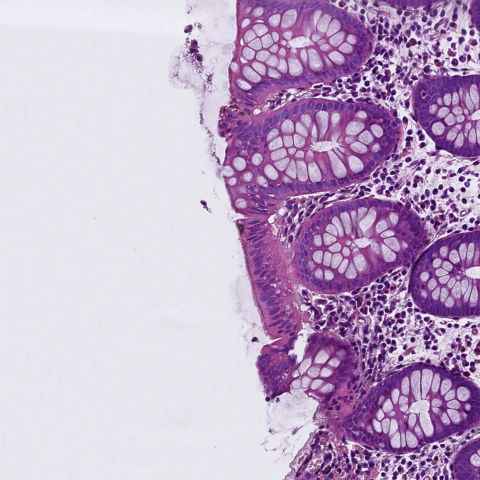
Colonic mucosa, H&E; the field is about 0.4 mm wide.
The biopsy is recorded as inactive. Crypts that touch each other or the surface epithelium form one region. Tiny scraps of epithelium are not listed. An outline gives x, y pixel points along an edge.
Epithelium makes up about 60% of the tissue, in 3 regions, 3 cut by the border.
Epithelium:
236,0 229,103 219,111 218,131 226,142 223,180 239,216 247,273 269,337 257,360 266,390 281,396 299,387 334,433 392,455 419,451 478,426 479,388 442,363 411,364 344,409 339,395 358,366 348,343 315,333 300,359 294,352 303,329 298,287 343,293 409,262 408,290 421,310 448,319 478,317 479,277 467,271 479,267 479,230 454,233 425,250 428,232 413,211 395,201 364,198 321,211 304,224 288,251 273,223 288,197 364,179 396,150 402,128 386,109 369,102 307,98 260,112 276,92 357,71 374,40 354,15 326,0
428,76 412,92 418,123 438,148 466,159 479,157 479,74
479,438 466,445 455,457 452,471 456,479 479,479